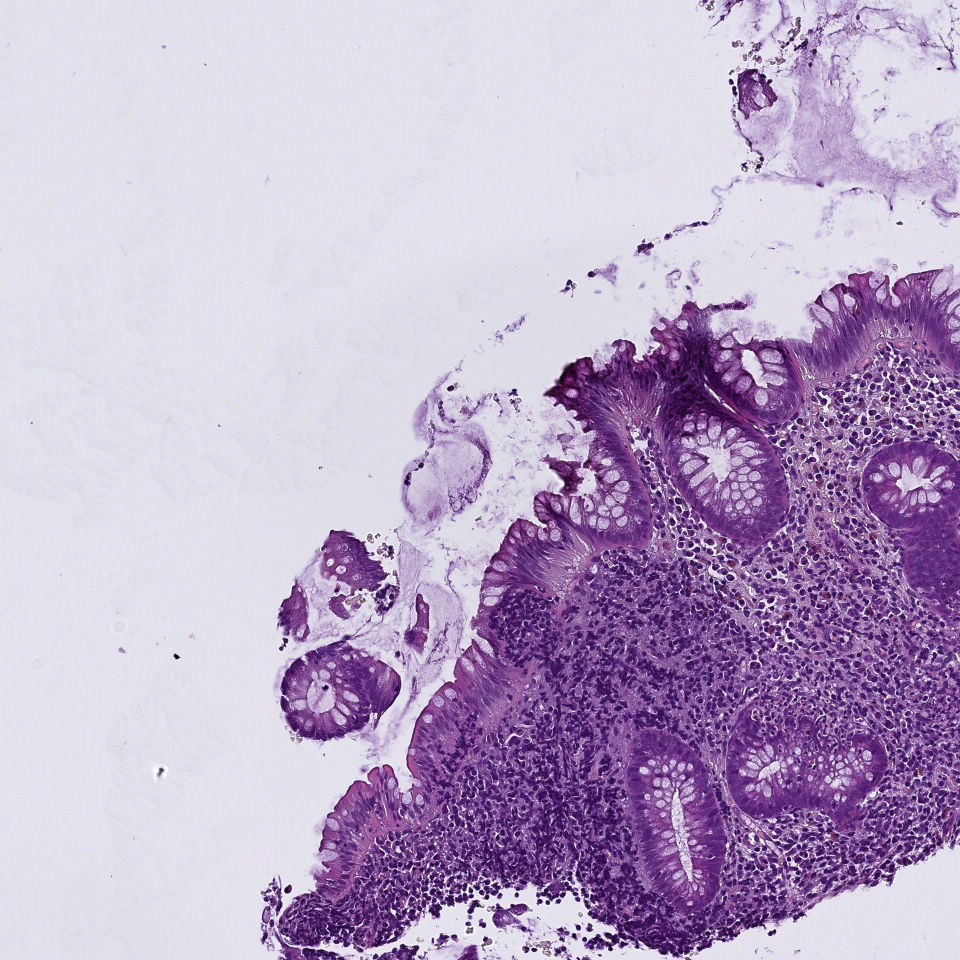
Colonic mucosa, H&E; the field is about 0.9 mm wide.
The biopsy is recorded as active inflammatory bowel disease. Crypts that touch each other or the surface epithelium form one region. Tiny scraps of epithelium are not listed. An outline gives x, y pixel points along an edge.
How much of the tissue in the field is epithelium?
About 30%.
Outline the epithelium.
(959, 288) (938, 291) (937, 269) (892, 283) (887, 276) (855, 273) (815, 301) (809, 340) (740, 342) (731, 330) (711, 327) (715, 314) (741, 309) (740, 303) (689, 302) (652, 330) (656, 346) (640, 358) (634, 344) (617, 340) (607, 361) (585, 357) (569, 366) (551, 395) (579, 424) (587, 459) (549, 461) (561, 488) (541, 491) (533, 502) (535, 519) (516, 521) (491, 557) (471, 623) (475, 636) (457, 659) (453, 679) (415, 722) (406, 757) (411, 786) (402, 790) (393, 768) (375, 767) (327, 816) (317, 894) (330, 900) (351, 884) (387, 817) (431, 817) (443, 761) (518, 691) (519, 674) (502, 646) (507, 600) (519, 592) (549, 598) (597, 549) (649, 541) (651, 507) (620, 431) (624, 410) (654, 423) (677, 488) (703, 519) (733, 540) (758, 545) (785, 520) (790, 497) (784, 472) (765, 437) (705, 387) (759, 422) (780, 422) (800, 406) (803, 367) (817, 377) (836, 375) (859, 363) (887, 331) (925, 341) (959, 373); excluding (702, 449) (711, 449) (717, 453) (723, 450) (729, 455) (726, 461) (727, 466) (725, 470) (727, 475) (725, 477) (718, 476) (714, 472) (709, 456) (702, 453)
(899, 442) (868, 464) (864, 497) (882, 521) (903, 531) (909, 589) (948, 616) (959, 610) (959, 463) (928, 442)
(295, 587) (282, 604) (279, 620) (285, 633) (301, 643) (310, 635) (310, 606) (305, 593)
(333, 532) (324, 543) (321, 570) (356, 591) (379, 589) (386, 578) (381, 564) (351, 534)
(419, 593) (416, 596) (415, 601) (416, 618) (414, 623) (405, 631) (404, 640) (409, 649) (417, 653) (422, 653) (428, 640) (428, 631) (431, 625) (431, 610) (423, 596)
(399, 674) (388, 664) (338, 641) (310, 651) (292, 664) (281, 684) (280, 705) (298, 735) (320, 742) (360, 730) (372, 715) (384, 713) (393, 704) (402, 687)
(649, 730) (631, 742) (627, 755) (635, 834) (650, 884) (689, 915) (719, 890) (728, 839) (708, 769) (673, 735)
(753, 698) (739, 715) (726, 759) (736, 804) (758, 819) (786, 810) (822, 811) (853, 828) (858, 804) (887, 769) (881, 743) (859, 718) (817, 697) (774, 691)
(281, 959) (324, 959) (326, 956) (321, 950) (312, 948) (298, 949) (285, 944) (283, 946) (284, 957)